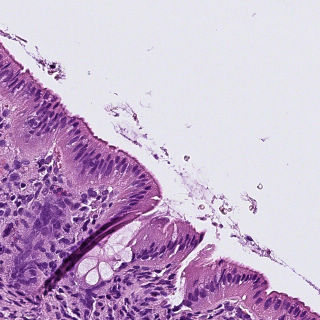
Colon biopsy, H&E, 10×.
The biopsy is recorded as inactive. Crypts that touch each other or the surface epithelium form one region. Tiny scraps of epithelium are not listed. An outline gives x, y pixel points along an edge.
Epithelium makes up about 45% of the tissue, in 3 regions, 2 cut by the border.
Epithelium:
0,40 0,95 15,111 12,139 28,153 56,148 77,183 117,190 110,212 63,262 63,273 94,296 136,265 176,266 202,243 203,233 187,221 159,215 162,192 153,174 133,156 99,139
59,198 50,197 37,206 37,216 32,226 35,235 50,237 61,227 65,218 65,210
183,272 182,304 189,309 239,299 258,319 319,319 299,299 272,290 258,271 224,258 211,261 213,244 200,249